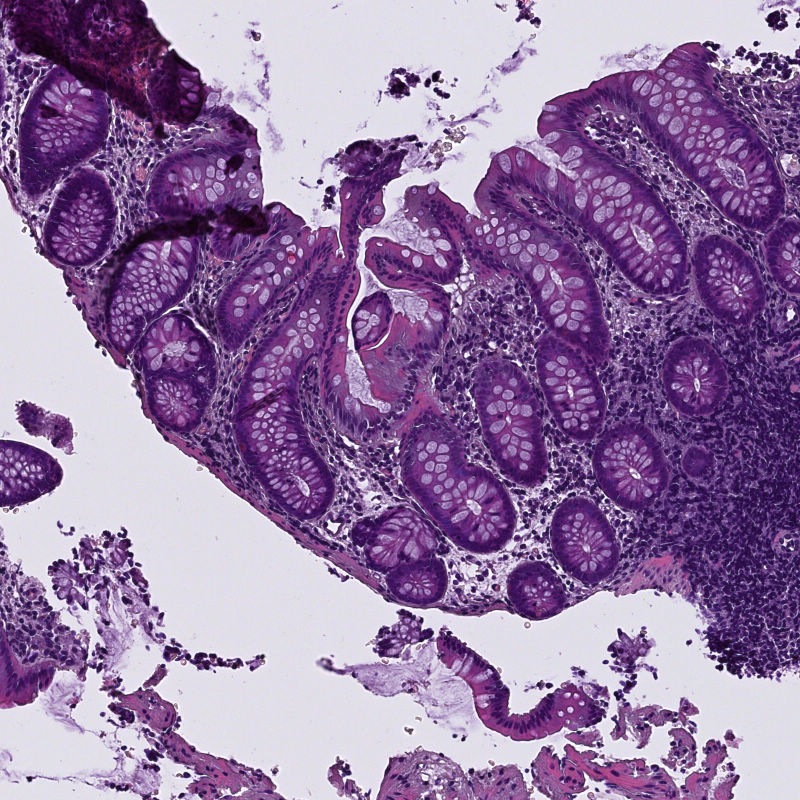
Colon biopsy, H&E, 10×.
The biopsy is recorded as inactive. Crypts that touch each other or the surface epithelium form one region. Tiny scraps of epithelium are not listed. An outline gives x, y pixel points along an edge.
Epithelium makes up about 45% of the tissue, in 17 regions, 3 cut by the border.
Epithelium:
83,62 55,68 22,115 20,182 31,198 50,189 66,168 96,153 109,132 111,112 103,85
784,185 763,141 717,93 715,53 705,43 686,43 654,69 618,72 549,101 536,130 554,164 516,146 498,153 474,195 475,213 433,184 409,187 403,211 413,235 371,237 364,263 424,308 396,311 377,291 351,312 360,237 384,218 385,188 401,176 408,152 390,150 370,172 351,169 339,190 339,227 312,229 282,203 263,202 257,132 224,102 221,87 177,63 169,112 182,125 206,121 214,134 168,157 153,174 148,197 171,220 145,230 120,258 103,290 104,340 143,374 144,413 170,433 194,431 207,416 219,368 211,343 172,308 196,278 208,224 212,249 223,260 248,254 263,239 216,308 227,354 289,290 301,288 284,320 253,351 236,395 233,429 250,472 300,520 316,520 331,506 335,481 310,440 299,401 300,380 315,363 328,417 359,444 397,435 401,476 454,543 487,555 509,542 517,513 502,484 465,458 460,436 430,396 431,365 452,322 446,287 486,290 503,279 522,281 551,332 539,343 536,366 555,423 581,442 607,415 593,365 606,357 611,335 590,267 518,197 552,204 631,283 666,296 688,275 686,240 656,192 592,141 588,125 595,115 635,121 724,215 762,231 778,218
92,171 79,173 66,184 46,223 45,254 59,267 77,269 99,260 115,233 118,212 111,190
710,235 694,249 694,276 699,296 716,317 733,324 747,324 765,306 764,283 753,260 739,246 720,235
791,220 780,225 766,242 766,264 780,287 799,295 799,223
486,362 479,368 474,386 484,441 504,474 523,486 539,485 545,479 549,459 536,394 512,363
685,339 667,356 662,373 663,386 668,399 687,416 700,416 716,409 722,402 728,378 723,363 710,344 701,339
0,439 0,508 26,504 60,483 62,470 49,454 27,443
19,405 18,420 28,433 34,436 47,436 58,448 70,445 74,432 67,419 61,416 49,416 30,402 22,402
358,522 352,545 371,569 385,576 398,601 425,609 444,596 449,579 437,557 437,538 416,512 398,506
567,500 552,521 551,540 556,558 571,577 593,584 608,578 621,557 613,529 603,513 588,500
622,422 600,439 593,468 599,485 615,504 638,511 662,495 670,473 653,433 643,424
695,449 686,455 683,461 683,467 691,476 701,478 707,474 713,462 711,457 701,449
0,617 0,709 29,704 40,692 45,692 54,681 56,669 49,662 21,666 10,649
55,561 50,566 49,573 53,577 53,590 56,596 70,605 78,602 86,610 89,605 81,591 87,591 98,582 100,577 90,560 85,559 83,562 88,572 83,574 80,572 77,563 72,564 63,559
377,631 373,650 384,659 407,661 411,658 411,646 435,645 441,662 469,686 482,722 515,741 537,741 561,730 590,728 605,716 599,703 573,684 549,694 530,711 511,712 509,690 493,666 451,634 436,634 431,628 423,628 423,618 406,609 398,612 396,624
524,563 513,571 507,583 508,594 515,608 533,621 556,616 564,609 567,600 561,581 543,562